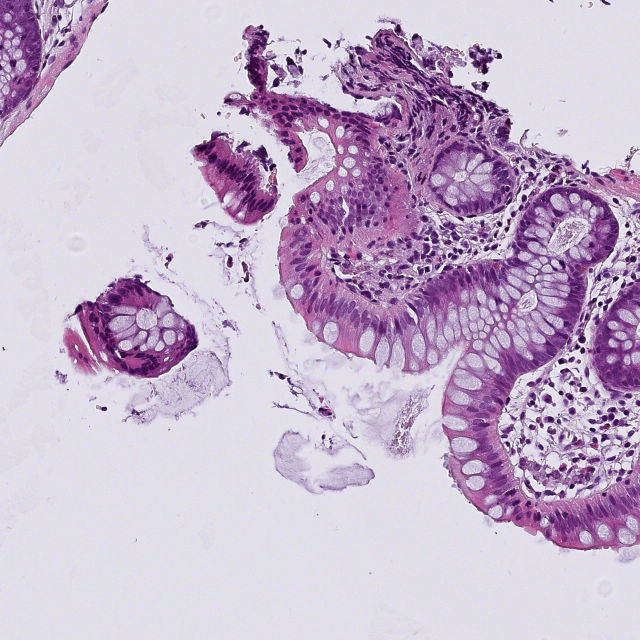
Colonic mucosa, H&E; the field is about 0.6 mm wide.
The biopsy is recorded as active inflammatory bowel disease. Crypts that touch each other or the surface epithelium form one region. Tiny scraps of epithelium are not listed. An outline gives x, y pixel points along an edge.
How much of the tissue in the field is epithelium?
About 50%.
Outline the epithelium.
(33, 0) (0, 0) (0, 120) (40, 79) (43, 41)
(247, 26) (241, 35) (248, 43) (246, 69) (254, 91) (250, 96) (228, 92) (224, 101) (261, 111) (273, 122) (290, 162) (300, 168) (309, 157) (300, 133) (324, 134) (334, 148) (334, 167) (294, 198) (280, 234) (280, 279) (295, 311) (321, 342) (345, 354) (373, 359) (382, 344) (390, 350) (400, 347) (403, 369) (412, 375) (436, 367) (463, 345) (447, 378) (442, 414) (462, 424) (445, 424) (450, 467) (468, 499) (495, 522) (540, 533) (565, 549) (639, 545) (639, 458) (618, 485) (543, 504) (523, 491) (499, 437) (499, 421) (515, 383) (564, 348) (582, 310) (590, 270) (617, 243) (620, 226) (608, 203) (581, 187) (553, 187) (522, 216) (508, 257) (479, 260) (443, 274) (395, 307) (367, 305) (323, 266) (327, 250) (356, 254) (415, 225) (405, 184) (378, 149) (380, 121) (368, 113) (269, 90) (263, 52) (268, 34) (259, 24)
(213, 133) (193, 153) (203, 176) (235, 222) (245, 226) (262, 222) (275, 210) (276, 195) (265, 188) (264, 176) (251, 154) (235, 152)
(451, 142) (437, 154) (422, 181) (434, 202) (457, 215) (478, 216) (512, 194) (516, 180) (502, 157) (483, 146)
(78, 306) (81, 330) (95, 360) (130, 376) (157, 377) (198, 344) (194, 326) (170, 299) (137, 279) (122, 280) (105, 297)
(639, 278) (613, 304) (594, 340) (597, 379) (623, 390) (639, 389)